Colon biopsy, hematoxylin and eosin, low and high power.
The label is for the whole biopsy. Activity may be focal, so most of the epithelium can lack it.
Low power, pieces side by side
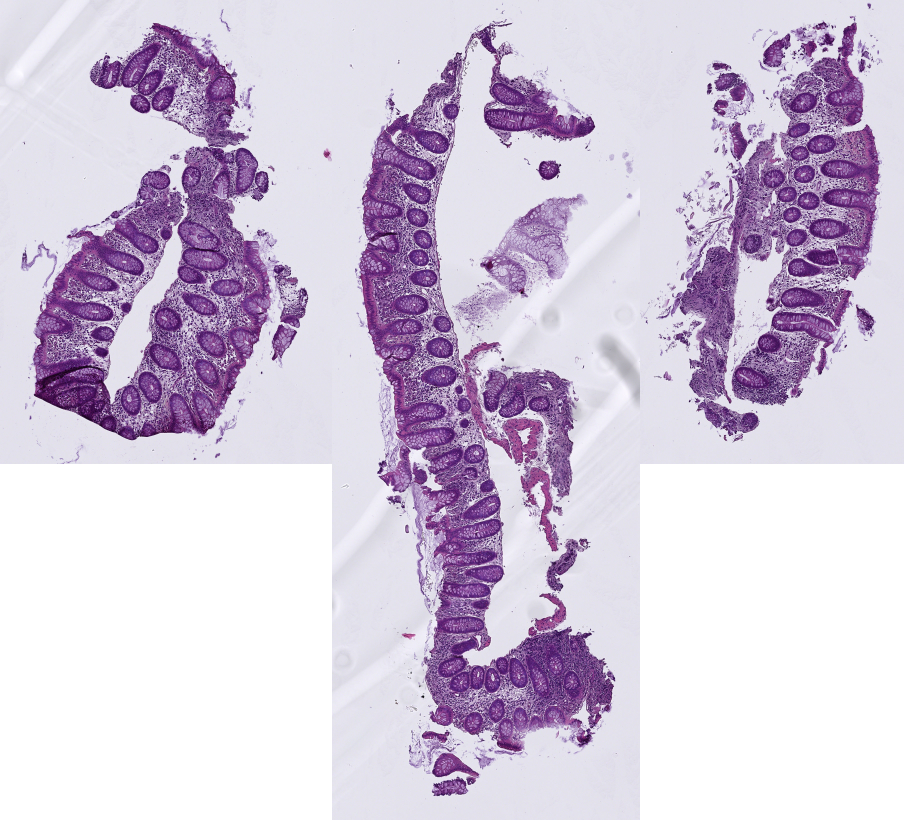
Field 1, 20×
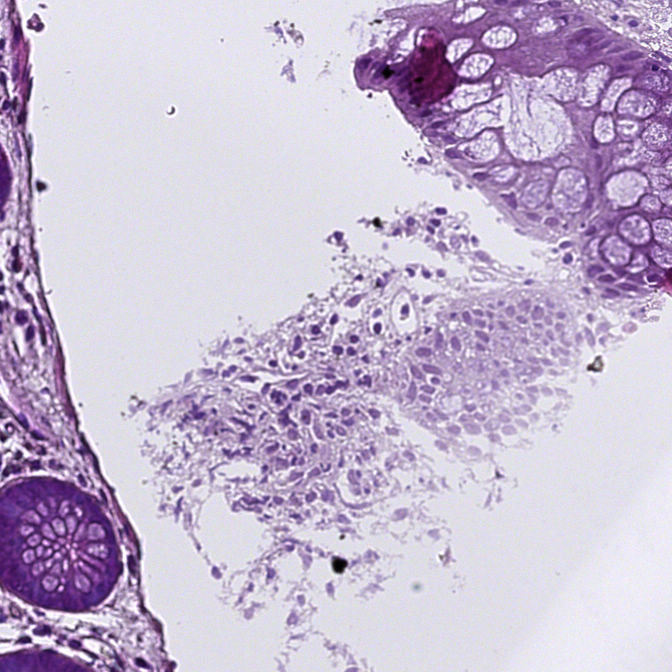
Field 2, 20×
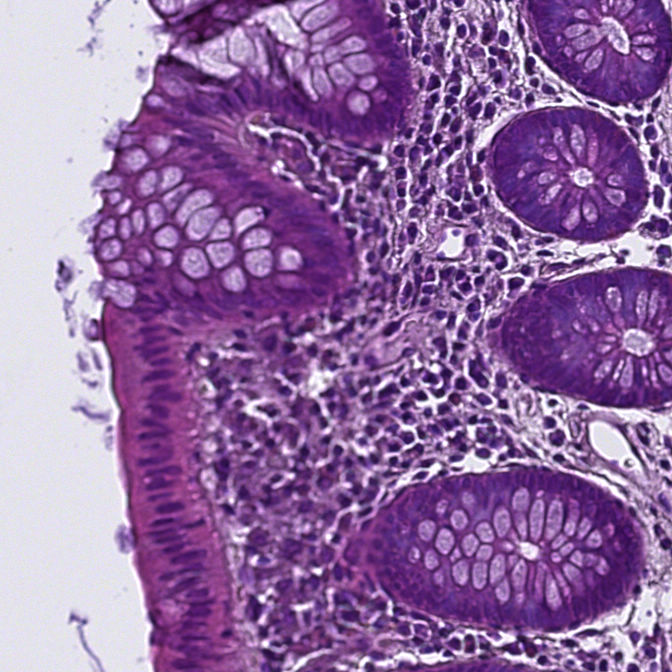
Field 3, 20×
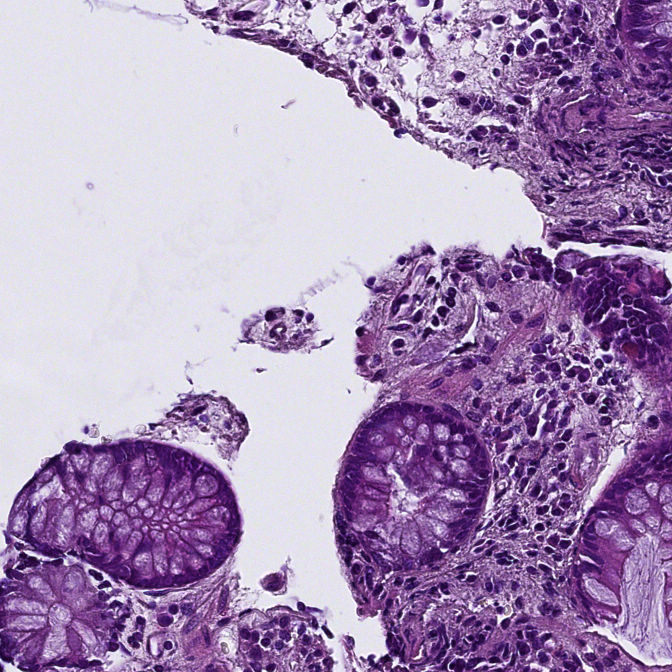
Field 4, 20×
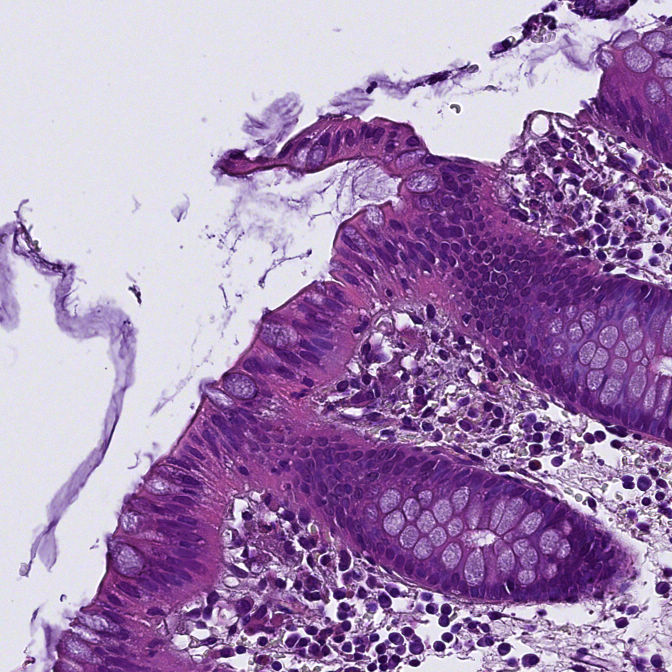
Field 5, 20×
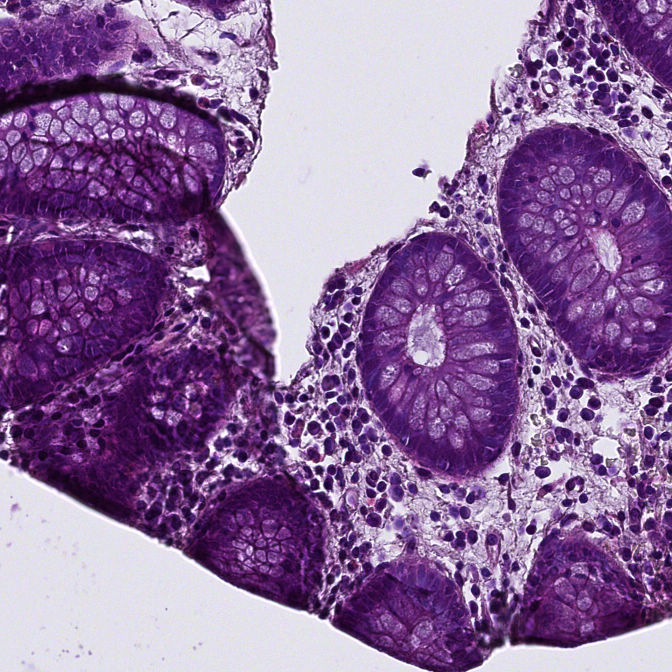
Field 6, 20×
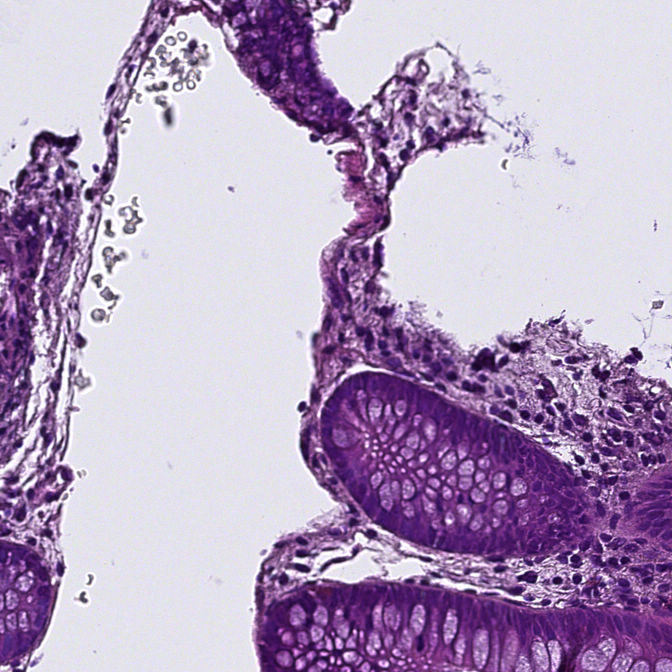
No active colitis: no neutrophils within the epithelium.